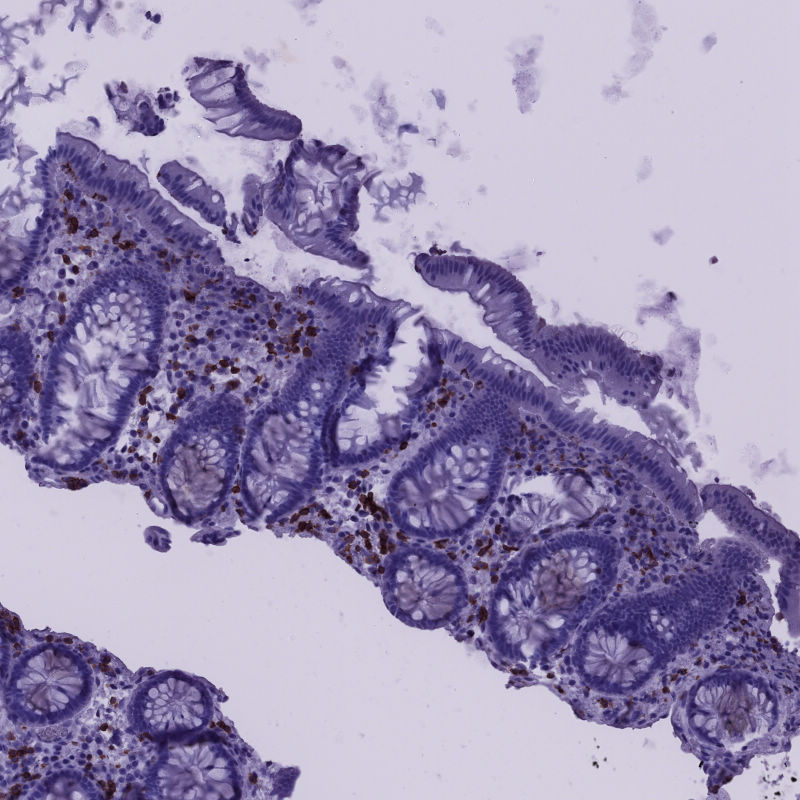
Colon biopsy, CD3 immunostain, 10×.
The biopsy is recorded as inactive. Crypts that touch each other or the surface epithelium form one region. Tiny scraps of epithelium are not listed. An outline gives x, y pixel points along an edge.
Epithelium:
0,99 0,164 15,177 0,192 0,295 32,273 60,175 169,247 217,268 227,264 222,240 239,245 270,223 303,253 359,274 307,273 292,284 289,299 312,309 322,330 256,413 241,455 237,396 221,393 178,422 158,462 165,509 188,524 213,517 238,474 251,519 279,522 319,488 326,460 352,469 405,447 449,367 473,383 472,396 386,489 385,508 407,536 457,539 486,519 523,436 525,413 621,464 679,520 695,527 711,514 731,534 671,585 626,596 585,624 572,654 585,685 607,696 639,692 720,629 739,593 756,604 764,626 783,622 791,637 799,636 799,535 741,489 693,480 670,448 646,431 581,404 595,387 604,400 648,411 675,377 664,357 630,346 601,325 550,324 514,273 473,255 421,253 412,265 432,289 465,295 522,362 442,327 417,303 378,293 373,260 356,241 362,200 377,212 407,210 409,187 393,185 365,155 340,143 307,140 300,118 257,97 241,63 198,57 186,86 218,134 266,146 262,173 243,179 239,209 230,209 220,189 177,159 160,167 156,187 137,165 59,131 40,157 18,140 9,119 14,103; excluding 410,325 423,334 417,342 417,350 421,359 410,370 412,376 409,382 393,388 397,396 398,409 395,412 381,411 378,400 371,394 371,389 379,384 382,371 389,370 395,364 393,351 406,344 402,334
40,4 40,11 43,14 51,15 55,13 58,6 71,6 72,17 68,28 73,31 80,26 88,33 92,31 107,8 104,0 45,0
120,86 112,95 112,106 118,118 127,122 134,131 146,136 161,133 165,123 155,113 149,96 142,90 133,91 124,85
16,325 0,328 0,428 19,419 35,380 33,345
148,263 102,271 69,306 39,394 37,463 62,473 90,465 119,439 157,375 170,289
613,490 582,469 565,469 557,473 553,480 563,495 560,501 534,491 509,497 506,512 510,530 519,537 528,538 591,523 604,515 613,504
0,624 0,703 4,702 12,721 30,726 54,724 74,717 89,704 93,676 81,654 63,643 47,643 29,650 12,666 10,635
391,555 382,594 386,606 400,621 414,628 435,629 461,614 468,597 468,584 461,567 424,548 405,549
612,538 563,534 515,560 490,600 488,635 498,659 547,663 615,584 622,552
139,686 127,717 133,730 156,746 156,758 125,799 242,799 239,762 225,738 211,728 215,701 207,682 167,669
294,767 282,768 273,777 273,795 280,799 284,799 291,794 299,776 299,771
763,678 730,671 699,680 686,696 691,731 703,742 718,745 740,741 747,732 774,730 781,718 780,701
26,799 104,799 95,783 83,772 74,768 64,768 39,782
Epithelium makes up about 60% of the tissue, in 13 regions, 7 cut by the border.